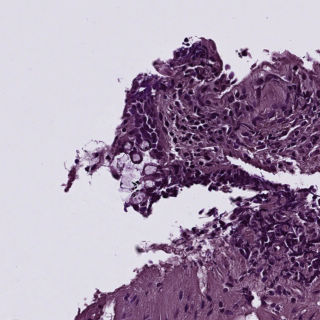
Colon biopsy, H&E, 10×.
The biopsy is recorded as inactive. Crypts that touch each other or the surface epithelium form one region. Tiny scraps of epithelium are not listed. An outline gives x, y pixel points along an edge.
Epithelium:
147,79 135,82 128,91 127,121 124,134 116,146 118,152 126,155 140,173 139,187 130,197 131,206 136,211 143,211 154,192 167,184 172,169 169,165 170,141 165,116 158,107
Epithelium makes up about 10% of the tissue, in 1 region.